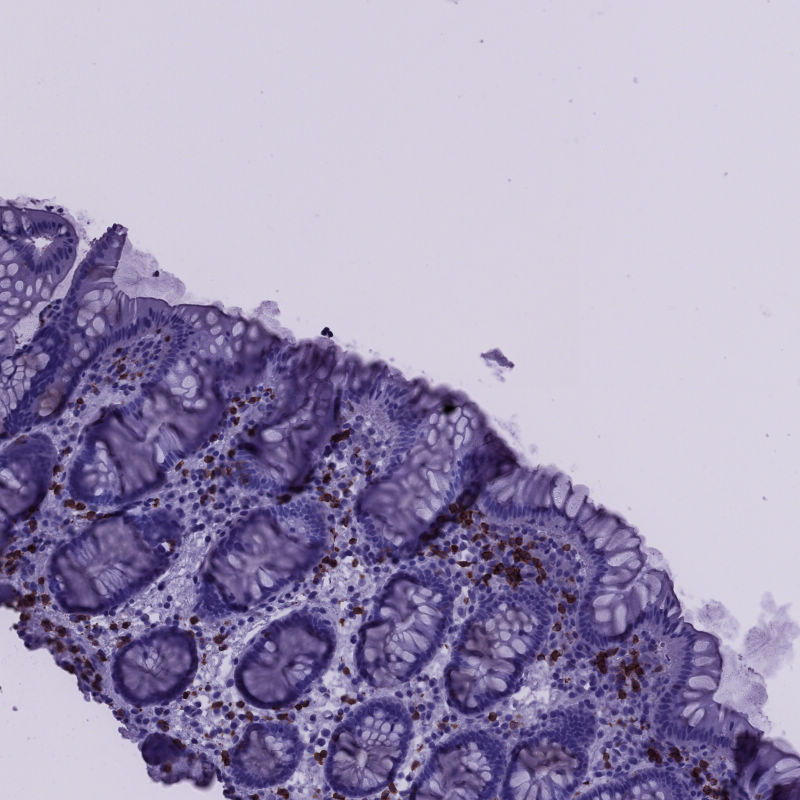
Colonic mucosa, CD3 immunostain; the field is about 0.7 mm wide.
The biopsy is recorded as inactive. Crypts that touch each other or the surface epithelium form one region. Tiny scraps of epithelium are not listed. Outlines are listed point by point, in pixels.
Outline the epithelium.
(0, 201) (0, 446) (58, 421) (84, 375) (111, 351) (152, 335) (164, 344) (138, 392) (88, 427) (68, 474) (78, 502) (122, 507) (154, 494) (222, 431) (229, 389) (268, 374) (281, 387) (279, 402) (237, 445) (232, 467) (247, 493) (293, 497) (241, 518) (210, 551) (192, 604) (200, 620) (215, 623) (264, 603) (318, 564) (330, 542) (328, 510) (296, 492) (331, 435) (363, 413) (387, 435) (383, 469) (353, 505) (375, 551) (386, 558) (421, 552) (465, 494) (488, 519) (534, 524) (565, 539) (586, 567) (580, 639) (603, 650) (647, 630) (667, 654) (669, 685) (652, 717) (658, 739) (728, 758) (755, 799) (799, 799) (799, 754) (718, 699) (722, 642) (693, 623) (638, 530) (562, 470) (524, 464) (466, 394) (408, 379) (328, 339) (283, 337) (214, 303) (129, 293) (116, 279) (124, 227) (108, 229) (81, 259) (70, 218)
(44, 435) (22, 438) (0, 455) (0, 550) (10, 542) (24, 515) (37, 509) (51, 484) (56, 453)
(184, 527) (161, 509) (139, 516) (102, 514) (54, 552) (47, 568) (49, 589) (70, 614) (98, 615) (116, 608) (165, 572)
(190, 632) (164, 627) (121, 647) (112, 665) (112, 679) (119, 694) (136, 706) (170, 701) (178, 696) (199, 669) (199, 653)
(330, 617) (297, 611) (261, 632) (235, 670) (236, 688) (258, 708) (281, 708) (306, 694) (336, 651) (336, 626)
(439, 572) (398, 573) (375, 599) (355, 650) (357, 670) (370, 684) (394, 688) (409, 681) (443, 646) (451, 608) (449, 583)
(540, 590) (491, 597) (463, 626) (446, 675) (447, 698) (457, 711) (486, 712) (518, 689) (551, 627) (551, 606)
(142, 746) (143, 757) (151, 765) (173, 760) (181, 754) (180, 741) (163, 734) (152, 735)
(295, 728) (282, 722) (249, 725) (231, 752) (230, 773) (237, 783) (257, 789) (286, 782) (304, 755) (304, 744)
(400, 703) (390, 698) (370, 701) (335, 730) (324, 769) (334, 790) (367, 797) (393, 783) (414, 738) (413, 721)
(596, 716) (582, 705) (553, 709) (548, 726) (512, 750) (508, 766) (495, 737) (456, 734) (432, 754) (408, 799) (492, 799) (498, 787) (501, 799) (568, 799) (588, 771)
(691, 798) (679, 777) (667, 770) (650, 767) (622, 780) (598, 785) (575, 799)
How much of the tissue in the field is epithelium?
About 60%.